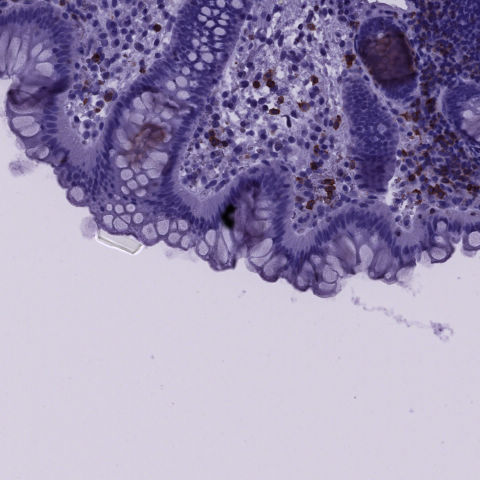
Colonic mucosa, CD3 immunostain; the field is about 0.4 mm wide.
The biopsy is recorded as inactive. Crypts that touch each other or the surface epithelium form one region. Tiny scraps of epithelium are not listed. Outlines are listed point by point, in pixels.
Epithelium:
(0, 8) (0, 81) (11, 82) (7, 125) (26, 157) (48, 167) (67, 201) (89, 214) (88, 228) (191, 253) (215, 272) (244, 263) (268, 284) (284, 282) (320, 299) (336, 297) (358, 275) (393, 286) (419, 266) (446, 264) (458, 252) (479, 255) (479, 216) (432, 213) (404, 229) (385, 202) (352, 206) (298, 234) (294, 183) (283, 165) (251, 169) (210, 196) (184, 185) (184, 154) (255, 0) (183, 0) (169, 44) (126, 86) (94, 144) (80, 137) (67, 108) (77, 25) (48, 3)
(348, 73) (342, 78) (340, 91) (346, 119) (346, 156) (355, 170) (359, 189) (369, 195) (385, 195) (398, 170) (400, 127) (368, 82)
(371, 17) (360, 27) (355, 49) (384, 97) (393, 104) (405, 104) (418, 88) (412, 47) (395, 19) (383, 15)
(463, 83) (445, 95) (444, 109) (456, 132) (479, 149) (479, 87)
Epithelium makes up about 55% of the tissue, in 4 regions, 2 cut by the border.